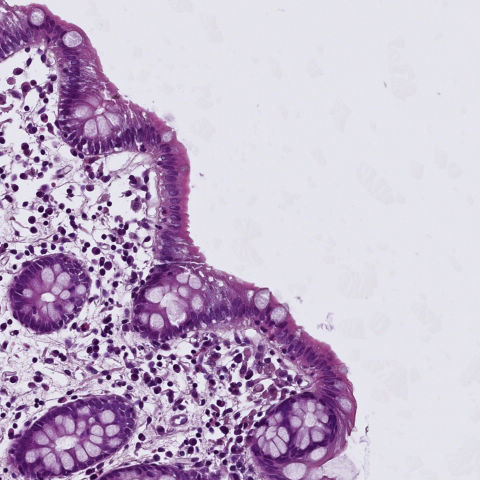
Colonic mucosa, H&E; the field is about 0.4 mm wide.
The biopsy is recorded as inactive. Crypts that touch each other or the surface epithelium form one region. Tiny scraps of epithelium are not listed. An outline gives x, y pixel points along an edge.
Epithelium makes up about 45% of the tissue, in 4 regions, 3 cut by the border.
Epithelium:
0,0 0,64 37,46 54,55 59,77 57,125 63,141 82,157 125,152 146,157 156,176 156,263 133,301 135,330 154,342 189,333 246,330 276,342 309,379 310,388 272,407 246,438 252,456 267,479 336,479 319,471 345,449 356,422 358,403 346,366 268,289 214,269 204,256 191,255 191,167 186,149 166,122 120,95 86,33 44,4
64,254 40,257 27,263 8,292 14,317 24,327 42,335 65,328 79,315 90,295 92,281 85,266
137,412 116,395 57,406 12,445 9,462 28,478 69,477 126,447 138,426
99,479 218,479 218,478 213,474 206,474 196,470 185,470 167,464 141,463 134,466 118,467 111,470